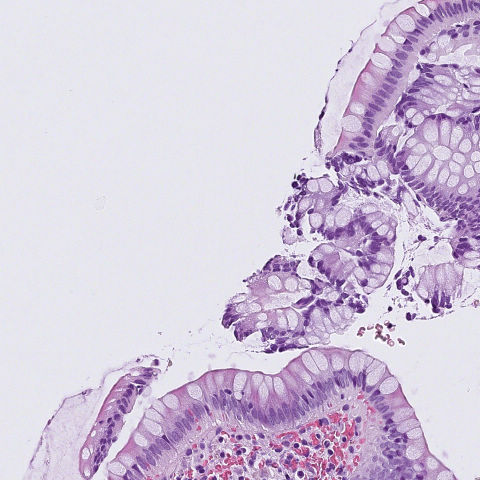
Colon biopsy, H&E, 10×.
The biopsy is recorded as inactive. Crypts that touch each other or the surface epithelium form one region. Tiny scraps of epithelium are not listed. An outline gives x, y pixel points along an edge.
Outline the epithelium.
479,0 423,0 426,15 412,6 388,25 383,36 394,48 383,54 389,65 366,66 344,112 359,127 339,136 328,164 337,182 303,175 291,185 298,192 290,226 299,228 307,216 312,232 323,239 308,259 319,275 304,279 299,260 273,258 250,289 260,308 245,313 238,302 227,306 222,324 239,341 259,332 272,352 300,354 277,374 217,369 160,400 160,431 141,421 113,459 123,471 110,471 106,479 154,479 204,425 235,420 285,428 348,395 365,405 379,433 374,462 351,479 458,479 424,436 412,437 404,428 417,416 401,386 383,390 392,374 387,370 371,383 366,368 352,368 354,350 322,343 364,311 394,266 393,220 355,208 344,224 336,221 350,191 397,205 415,194 454,224 453,260 425,265 413,287 426,305 451,309 464,292 464,269 479,271 479,67 438,63 466,44 479,55; excluding 310,292 308,296 299,299 290,306 278,307 269,310 265,310 263,308 266,303 269,303 273,300 274,295 280,293 292,294 298,292 300,289 308,290
158,359 153,360 148,367 138,367 123,376 106,397 90,433 79,449 78,471 83,478 91,479 98,471 111,446 117,441 125,423 124,416 132,411 136,399 154,380 157,380 161,372
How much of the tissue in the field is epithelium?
About 65%.